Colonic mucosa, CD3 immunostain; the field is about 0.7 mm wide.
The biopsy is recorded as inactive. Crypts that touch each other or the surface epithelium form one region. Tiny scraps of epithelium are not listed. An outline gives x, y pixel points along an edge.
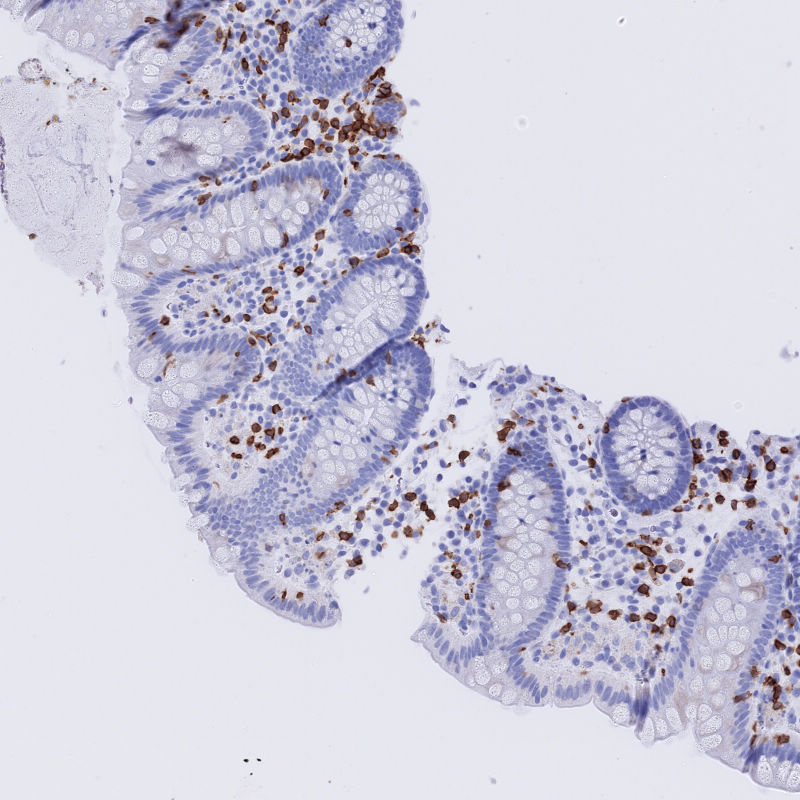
Epithelium:
0,0 66,51 111,73 124,62 123,126 131,140 111,276 128,322 128,364 160,421 150,430 213,562 277,616 311,628 335,625 342,610 315,584 293,589 278,576 278,536 330,524 415,437 435,395 432,358 412,338 428,298 423,269 396,254 372,257 320,295 300,334 285,343 275,378 318,405 285,453 239,491 218,478 203,423 256,375 262,352 238,330 184,337 164,307 182,280 237,273 309,241 335,208 342,246 356,253 392,247 421,221 421,180 393,153 354,174 343,200 342,175 327,159 288,163 222,191 185,192 238,172 271,135 263,113 242,100 205,107 174,100 219,62 224,35 213,8 220,0
400,0 331,0 293,48 297,79 311,92 335,97 372,77 401,45
384,84 377,91 376,97 371,103 369,127 379,136 396,137 399,135 401,121 406,115 406,107 399,93 389,85
509,445 493,467 484,504 475,630 459,633 427,616 411,640 491,700 511,697 514,706 558,708 592,702 611,719 623,712 621,725 633,726 648,745 691,725 706,755 764,788 799,792 799,740 764,734 755,721 755,689 788,588 799,617 799,496 787,556 781,534 763,519 745,521 712,551 670,659 653,683 633,687 607,675 542,671 530,654 570,588 573,515 550,439 536,434
636,397 610,414 600,449 616,496 636,513 656,515 681,500 691,485 693,444 688,427 668,403
Epithelium makes up about 60% of the tissue, in 5 regions, 3 cut by the border.